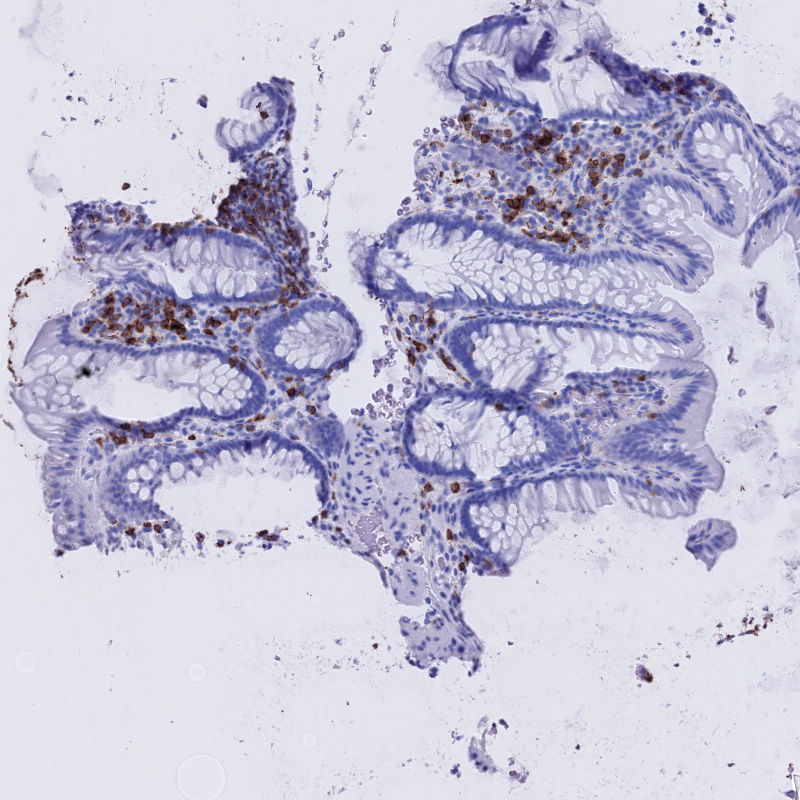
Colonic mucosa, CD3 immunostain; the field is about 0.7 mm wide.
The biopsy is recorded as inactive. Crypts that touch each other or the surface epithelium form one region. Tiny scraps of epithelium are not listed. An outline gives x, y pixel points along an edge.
Epithelium:
275,87 259,83 242,99 241,108 255,112 255,120 247,123 237,118 225,118 217,125 215,137 231,160 239,160 263,148 283,125 286,100
725,111 697,116 682,139 684,160 711,192 654,172 621,194 627,224 646,243 672,249 675,259 624,247 563,253 497,224 433,212 404,217 371,243 359,243 356,268 367,289 384,300 435,309 593,310 662,329 486,317 451,332 448,346 473,386 436,387 404,417 408,460 432,478 475,476 471,449 483,438 480,420 488,408 508,431 496,443 507,459 496,467 497,479 560,462 570,439 552,412 550,388 564,375 570,381 656,379 672,385 664,408 617,428 602,450 625,465 678,471 682,483 661,485 620,472 552,473 464,501 465,533 506,576 520,561 525,542 535,530 545,531 554,513 587,520 611,504 609,480 628,507 663,519 694,515 706,491 718,492 725,480 725,467 706,441 718,385 701,328 657,284 693,293 711,276 714,250 688,224 696,216 729,238 743,236 740,255 747,263 790,237 799,282 799,193 781,196 783,175 746,125; excluding 559,330 564,329 568,332 571,332 573,329 575,329 578,333 579,336 578,339 581,343 584,345 588,345 591,342 593,344 593,348 591,351 592,353 591,362 597,367 600,367 603,364 608,362 612,356 618,356 622,360 629,357 636,362 637,360 635,356 638,355 641,358 642,363 653,362 655,359 658,362 648,371 642,369 633,369 632,368 629,369 628,368 615,367 610,372 601,373 597,371 590,373 584,372 580,369 568,373 565,376 564,375 564,366 569,362 565,355 565,352 573,350 576,347 576,345 574,342 575,338 573,336 570,336 567,339 565,339 559,333; excluding 397,271 398,269 406,270 412,265 412,257 403,249 405,241 442,251 457,247 458,251 462,253 469,249 476,254 475,258 468,263 462,261 459,263 459,267 455,271 457,282 453,282 449,289 435,294 415,290 405,277; excluding 733,154 738,155 741,162 747,165 751,174 749,178 750,187 748,190 746,190 736,179 733,170 730,169 727,165 730,157
601,0 558,0 538,19 521,14 486,19 465,30 454,45 441,43 430,71 442,90 469,102 504,104 540,116 540,102 516,84 547,82 551,62 561,51 560,28 579,23 581,6 593,8
601,19 578,33 577,42 562,62 569,64 571,72 581,79 593,66 599,68 610,81 611,90 608,93 598,93 593,103 579,98 571,104 566,95 562,95 558,115 554,119 558,125 575,120 646,123 661,111 651,90 652,79 639,66 616,51 619,41
796,102 786,103 759,126 767,143 790,158 799,157 799,103
74,235 84,274 143,284 181,305 267,303 285,285 269,251 214,227 84,227; excluding 162,263 168,266 173,272 182,274 186,271 191,271 193,273 191,279 183,288 185,291 191,292 192,295 189,298 182,298 177,294 173,286 168,281 166,271 161,265
246,363 207,345 140,349 88,341 67,315 43,324 25,357 34,377 14,399 26,426 47,444 41,480 53,536 63,550 98,541 99,518 78,475 86,436 96,429 159,433 193,417 221,422 255,414 266,386; excluding 75,387 85,379 101,379 116,369 137,365 138,382 148,379 170,391 184,389 196,401 157,419 123,420 88,407
363,333 342,303 315,299 265,324 258,332 257,347 266,364 281,372 327,377 350,366 363,344
329,473 308,448 278,433 268,432 253,439 220,441 188,452 172,452 160,447 140,449 107,468 98,487 97,499 118,515 131,519 155,519 163,515 155,495 166,481 176,485 201,479 208,471 248,472 250,469 241,463 248,457 250,460 271,460 290,480 297,475 312,477 317,481 315,497 324,503 330,494
304,428 307,438 328,455 337,455 344,446 345,429 339,421 332,417 323,418
720,518 700,521 687,537 689,552 709,566 714,565 737,540 737,532 733,525
Epithelium makes up about 50% of the tissue, in 11 regions, 3 cut by the border.